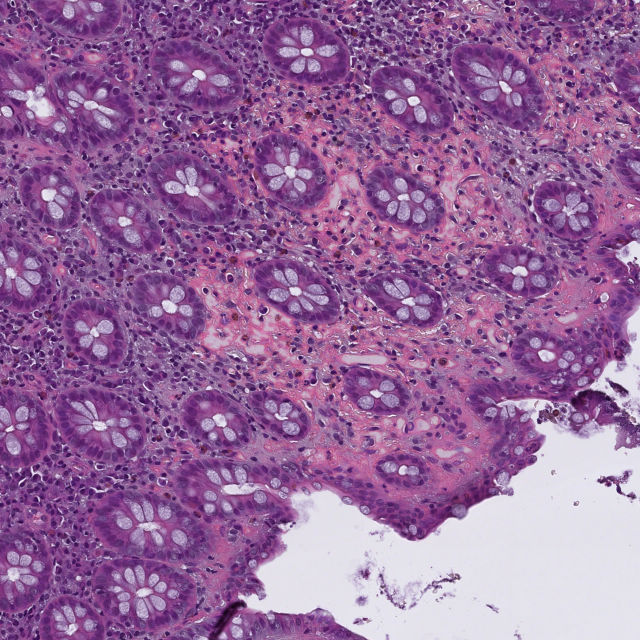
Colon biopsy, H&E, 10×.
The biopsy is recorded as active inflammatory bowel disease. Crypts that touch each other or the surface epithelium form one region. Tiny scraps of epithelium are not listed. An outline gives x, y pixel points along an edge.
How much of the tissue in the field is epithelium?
About 45%.
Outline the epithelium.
0,48 1,142 87,154 124,139 133,129 134,102 128,89 109,75 83,66 48,71 27,55
29,0 45,21 84,39 108,35 121,15 118,0
154,52 152,75 176,100 205,111 225,109 239,100 243,91 239,73 214,52 180,40 167,41
269,31 264,43 267,58 290,81 325,87 346,75 350,65 348,51 341,40 316,20 284,19
375,74 375,100 390,120 416,135 435,135 450,127 452,106 426,77 398,66 388,66
457,50 454,73 479,108 525,132 542,126 550,108 533,69 519,55 484,44 469,44
521,0 544,18 566,26 581,22 592,11 595,0
632,59 616,72 615,84 623,99 639,113 639,59
0,237 0,305 18,312 34,310 46,303 55,290 52,269 30,244 15,237
23,177 20,186 22,202 32,219 58,230 74,226 82,209 81,194 75,180 53,164 39,164
639,149 622,152 615,162 619,181 639,216 618,223 592,248 603,278 597,294 582,304 573,320 534,328 518,338 511,351 511,374 479,377 463,392 467,411 484,426 489,443 451,489 418,500 395,499 359,468 310,455 262,463 196,459 174,478 179,502 152,490 124,490 97,508 95,532 122,556 104,564 93,581 102,613 86,600 63,596 46,608 42,638 104,639 103,615 147,633 186,618 197,589 178,567 208,559 217,545 212,528 194,517 193,510 213,521 262,517 265,522 233,554 213,611 165,639 368,639 317,611 262,612 245,602 260,589 259,569 283,548 283,536 297,514 295,495 333,492 402,537 418,541 498,494 535,461 543,439 529,413 517,405 520,401 566,403 575,434 614,428 624,447 639,446 639,424 593,388 606,366 623,361 632,349 628,320 639,306 639,265 625,262 621,252 639,240
90,204 93,222 105,236 136,254 149,253 159,245 162,234 158,221 136,197 121,190 105,190
151,164 148,172 151,186 162,204 178,216 199,224 219,225 235,215 238,197 233,185 200,159 170,151
264,138 254,156 254,174 265,191 288,209 307,213 321,207 333,183 319,154 299,137 285,132
367,175 364,199 382,221 414,235 438,231 446,224 447,207 439,190 418,174 380,165
485,258 487,278 516,297 529,299 543,295 554,288 560,275 558,266 549,257 520,244 500,245
543,184 536,193 534,211 553,235 570,241 580,240 599,226 596,206 589,195 563,181
78,301 64,320 64,332 70,345 101,366 118,362 126,350 127,337 116,308 97,298
137,281 133,300 140,318 183,341 197,341 206,334 209,311 192,285 168,273 149,273
255,272 253,284 260,300 293,321 326,326 340,313 329,280 300,261 274,259
344,379 343,391 347,399 366,417 397,417 410,406 409,388 404,381 391,373 356,367
367,285 367,295 388,317 403,327 424,331 435,326 443,315 444,303 441,296 409,274 403,272 379,274
4,389 0,391 0,462 23,467 36,462 47,449 50,422 45,407 32,394
58,399 55,413 60,430 68,443 86,457 102,463 120,463 134,457 145,445 148,435 145,420 134,405 115,393 82,387 67,391
184,403 183,421 191,434 218,451 239,451 253,441 251,420 228,396 205,390 193,394
251,396 248,407 263,429 287,442 298,442 309,435 313,424 311,417 295,397 273,389 264,389
373,464 373,470 383,481 405,493 421,492 436,477 427,460 411,451 391,450
30,526 19,526 0,536 0,609 7,612 30,606 51,580 53,563 48,546